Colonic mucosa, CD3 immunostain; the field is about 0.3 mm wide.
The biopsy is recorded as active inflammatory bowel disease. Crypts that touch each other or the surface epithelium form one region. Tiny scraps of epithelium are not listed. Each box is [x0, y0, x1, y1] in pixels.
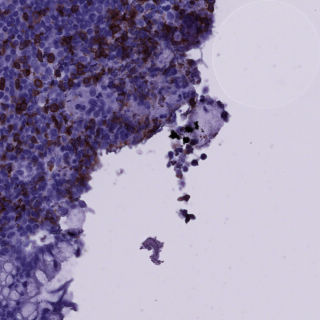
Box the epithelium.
[0, 233, 80, 319]
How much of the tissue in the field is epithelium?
About 10%.